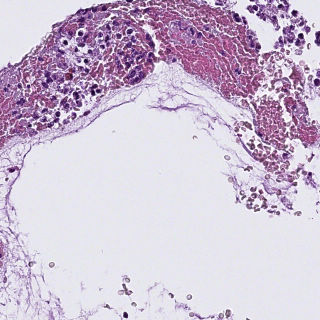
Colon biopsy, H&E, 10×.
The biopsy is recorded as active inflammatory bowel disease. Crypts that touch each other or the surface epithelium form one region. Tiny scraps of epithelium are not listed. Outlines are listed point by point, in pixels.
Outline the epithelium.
There is no epithelium in this field.